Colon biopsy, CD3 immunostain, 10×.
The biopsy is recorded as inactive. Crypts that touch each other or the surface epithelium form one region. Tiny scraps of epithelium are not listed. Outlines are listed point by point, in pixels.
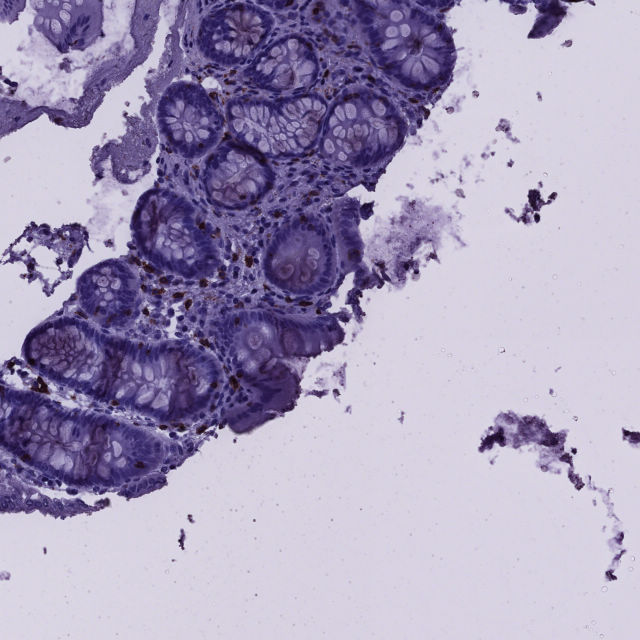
Epithelium:
0,0 1,22 14,22 30,7 33,25 60,52 88,47 103,31 106,0
157,108 160,132 188,158 203,155 226,130 200,178 209,202 224,210 264,199 277,163 317,157 341,170 373,167 392,158 407,136 399,108 380,93 357,87 330,100 313,89 321,68 311,43 289,33 267,44 273,18 244,2 208,14 197,44 215,63 242,64 246,76 273,98 236,96 221,111 206,92 182,82 165,92
352,0 361,38 386,75 415,91 449,81 456,49 443,22 407,0
499,0 508,4 509,9 515,14 524,13 530,3 534,5 538,11 538,15 528,35 529,37 542,36 548,33 566,13 566,8 561,5 563,2 585,0
144,193 130,223 139,252 160,270 187,279 213,273 220,263 214,239 195,224 195,209 188,200 161,187
373,202 346,198 332,203 320,218 302,214 288,221 267,242 263,275 284,292 302,296 324,291 337,273 353,273 361,290 382,288 390,278 384,268 367,266 359,232 361,220 373,212
23,344 27,363 44,377 161,423 195,419 221,382 215,359 194,346 119,339 72,317 46,321
108,258 85,269 77,282 81,306 97,322 123,327 136,318 139,285 125,261
335,316 259,310 212,323 211,332 228,352 247,397 243,406 226,414 235,433 249,433 294,409 301,379 285,361 313,359 340,345 346,333
0,468 0,513 30,513 37,510 45,515 65,519 96,510 94,506 78,498 62,502 42,494 34,499 34,487 27,480
0,384 0,447 70,485 120,486 128,500 166,485 166,477 155,472 165,455 157,436
Epithelium makes up about 50% of the tissue, in 11 regions, 5 cut by the border.